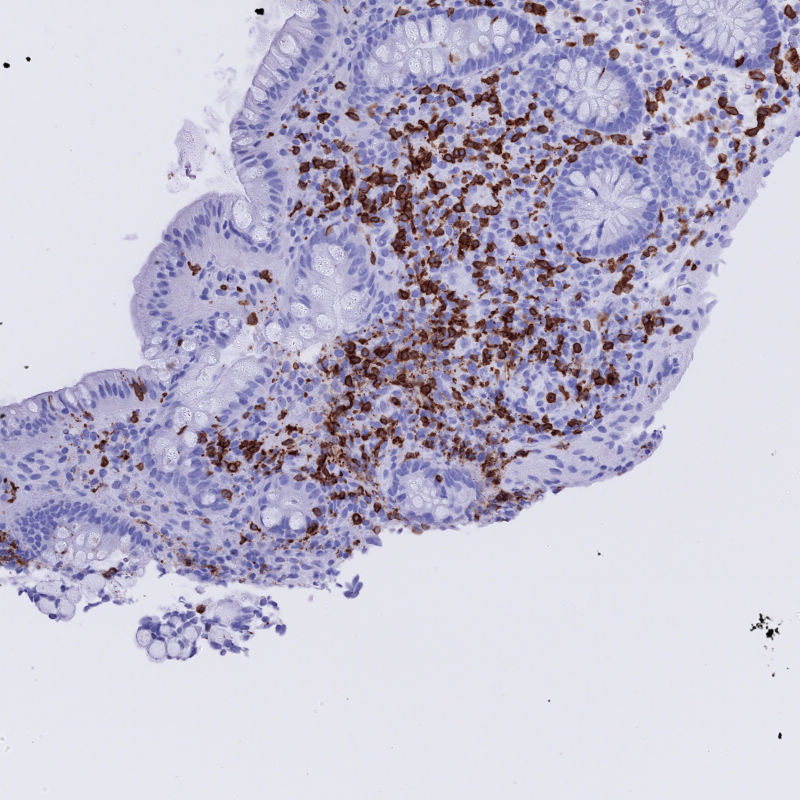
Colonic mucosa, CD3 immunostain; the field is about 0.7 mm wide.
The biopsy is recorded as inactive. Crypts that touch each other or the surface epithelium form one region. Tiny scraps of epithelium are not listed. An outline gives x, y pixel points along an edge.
Epithelium:
(366, 0) (289, 0) (291, 14) (228, 126) (243, 190) (205, 193) (180, 209) (132, 281) (129, 313) (145, 363) (91, 371) (71, 386) (0, 404) (0, 452) (40, 451) (72, 424) (156, 409) (135, 449) (140, 471) (204, 513) (230, 510) (233, 494) (207, 456) (210, 439) (311, 346) (358, 333) (392, 298) (361, 229) (342, 222) (319, 228) (299, 249) (279, 305) (263, 315) (202, 305) (193, 286) (202, 263) (222, 250) (276, 265) (288, 257) (289, 180) (274, 128) (328, 58) (339, 16)
(538, 33) (529, 19) (488, 5) (397, 13) (358, 48) (346, 112) (366, 114) (407, 91) (504, 66) (530, 53)
(529, 71) (534, 93) (579, 128) (614, 136) (633, 133) (642, 124) (642, 87) (611, 54) (567, 44) (542, 54)
(649, 0) (664, 28) (708, 65) (760, 75) (779, 60) (783, 31) (773, 0)
(701, 149) (684, 137) (666, 137) (651, 156) (652, 174) (612, 146) (570, 160) (550, 195) (555, 233) (568, 251) (587, 261) (616, 258) (640, 247) (657, 226) (663, 198) (691, 206) (712, 189) (712, 170)
(16, 508) (12, 526) (46, 570) (38, 585) (16, 586) (16, 594) (50, 620) (70, 621) (83, 597) (84, 613) (108, 602) (127, 604) (133, 598) (127, 589) (157, 556) (135, 523) (88, 497) (57, 495)
(271, 479) (254, 505) (254, 518) (262, 530) (273, 537) (293, 540) (310, 536) (325, 525) (330, 514) (329, 500) (315, 482) (289, 473)
(396, 465) (387, 494) (406, 516) (438, 526) (472, 524) (486, 502) (486, 484) (470, 466) (439, 466) (423, 457)
(287, 625) (275, 614) (280, 607) (270, 594) (256, 595) (246, 590) (234, 590) (222, 598) (214, 600) (207, 597) (196, 603) (181, 596) (179, 600) (183, 610) (167, 610) (160, 617) (143, 617) (134, 641) (152, 662) (186, 661) (198, 653) (199, 639) (220, 653) (248, 654) (249, 648) (241, 646) (239, 640) (248, 641) (256, 629) (272, 628) (283, 636)
Epithelium makes up about 40% of the tissue, in 9 regions, 2 cut by the border.